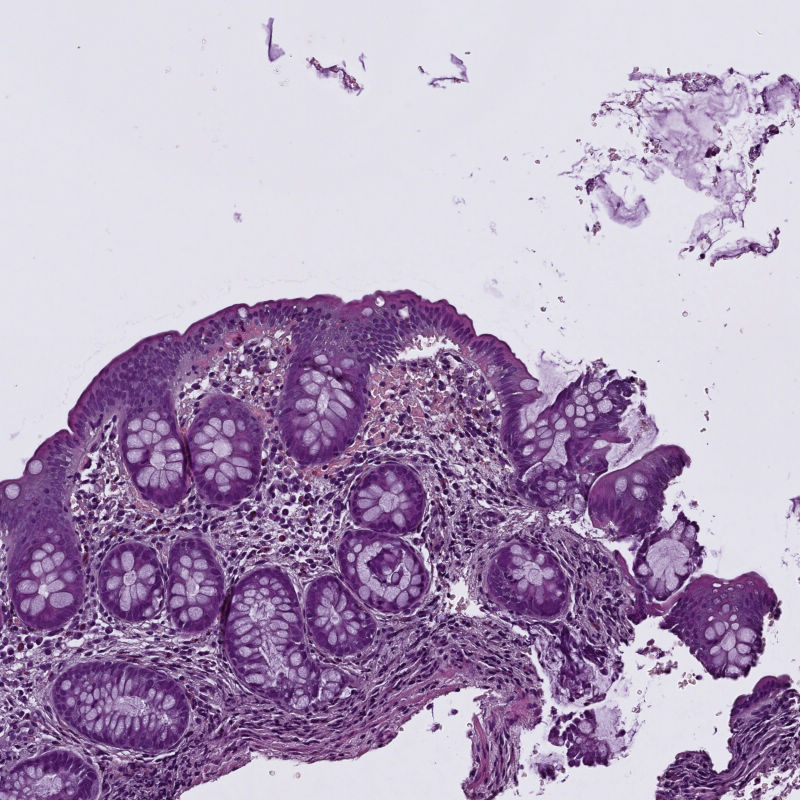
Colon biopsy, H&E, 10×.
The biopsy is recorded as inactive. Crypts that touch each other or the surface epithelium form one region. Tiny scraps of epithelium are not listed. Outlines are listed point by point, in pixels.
Epithelium:
(0, 483) (0, 538) (7, 545) (12, 602) (28, 625) (55, 629) (78, 612) (86, 589) (71, 518) (74, 478) (93, 435) (114, 414) (120, 415) (121, 460) (144, 499) (160, 507) (175, 506) (193, 479) (209, 501) (233, 506) (257, 483) (263, 424) (242, 401) (215, 394) (184, 434) (178, 427) (176, 381) (186, 369) (210, 364) (246, 341) (279, 337) (288, 357) (278, 413) (282, 437) (298, 461) (319, 466) (352, 444) (364, 422) (370, 384) (392, 370) (401, 353) (435, 339) (452, 342) (472, 361) (499, 400) (500, 435) (514, 466) (515, 493) (539, 510) (588, 517) (599, 528) (639, 544) (631, 573) (620, 553) (612, 551) (636, 597) (626, 609) (629, 620) (636, 624) (648, 615) (663, 614) (665, 628) (712, 676) (736, 680) (757, 664) (765, 647) (764, 618) (778, 602) (754, 573) (691, 579) (702, 552) (700, 529) (684, 518) (669, 528) (659, 527) (665, 491) (690, 461) (682, 448) (662, 445) (625, 468) (609, 471) (610, 453) (628, 442) (621, 423) (633, 393) (625, 381) (588, 372) (534, 413) (544, 395) (511, 348) (489, 333) (478, 333) (472, 320) (446, 301) (411, 290) (377, 291) (351, 302) (320, 294) (234, 303) (184, 331) (144, 339) (94, 378) (70, 411) (66, 427) (36, 450) (22, 475)
(399, 463) (376, 467) (353, 487) (349, 506) (357, 528) (340, 543) (342, 578) (322, 576) (307, 591) (308, 627) (333, 655) (349, 656) (372, 643) (377, 628) (372, 610) (407, 612) (428, 591) (423, 559) (400, 538) (419, 526) (427, 497) (418, 476)
(98, 573) (98, 591) (118, 619) (136, 624) (164, 612) (189, 635) (205, 631) (218, 619) (223, 645) (244, 687) (302, 716) (325, 714) (343, 704) (354, 681) (340, 668) (311, 657) (297, 593) (277, 567) (251, 571) (226, 593) (217, 558) (199, 537) (177, 541) (165, 568) (152, 549) (137, 542) (117, 547)
(501, 549) (486, 575) (486, 588) (499, 605) (542, 619) (557, 617) (569, 608) (571, 586) (552, 552) (526, 539)
(99, 779) (93, 766) (77, 755) (53, 751) (5, 772) (0, 799) (90, 799)
(52, 687) (51, 702) (61, 719) (88, 740) (115, 748) (167, 750) (190, 720) (183, 688) (152, 667) (89, 661) (68, 669)
(551, 733) (552, 743) (564, 747) (570, 758) (587, 765) (604, 765) (613, 757) (609, 743) (599, 735) (599, 724) (591, 711) (586, 711) (576, 718) (564, 731) (554, 730)
(789, 679) (786, 676) (766, 676) (761, 679) (749, 693) (742, 694) (734, 702) (732, 714) (739, 716) (770, 699) (789, 686)
Epithelium makes up about 45% of the tissue, in 8 regions, 2 cut by the border.